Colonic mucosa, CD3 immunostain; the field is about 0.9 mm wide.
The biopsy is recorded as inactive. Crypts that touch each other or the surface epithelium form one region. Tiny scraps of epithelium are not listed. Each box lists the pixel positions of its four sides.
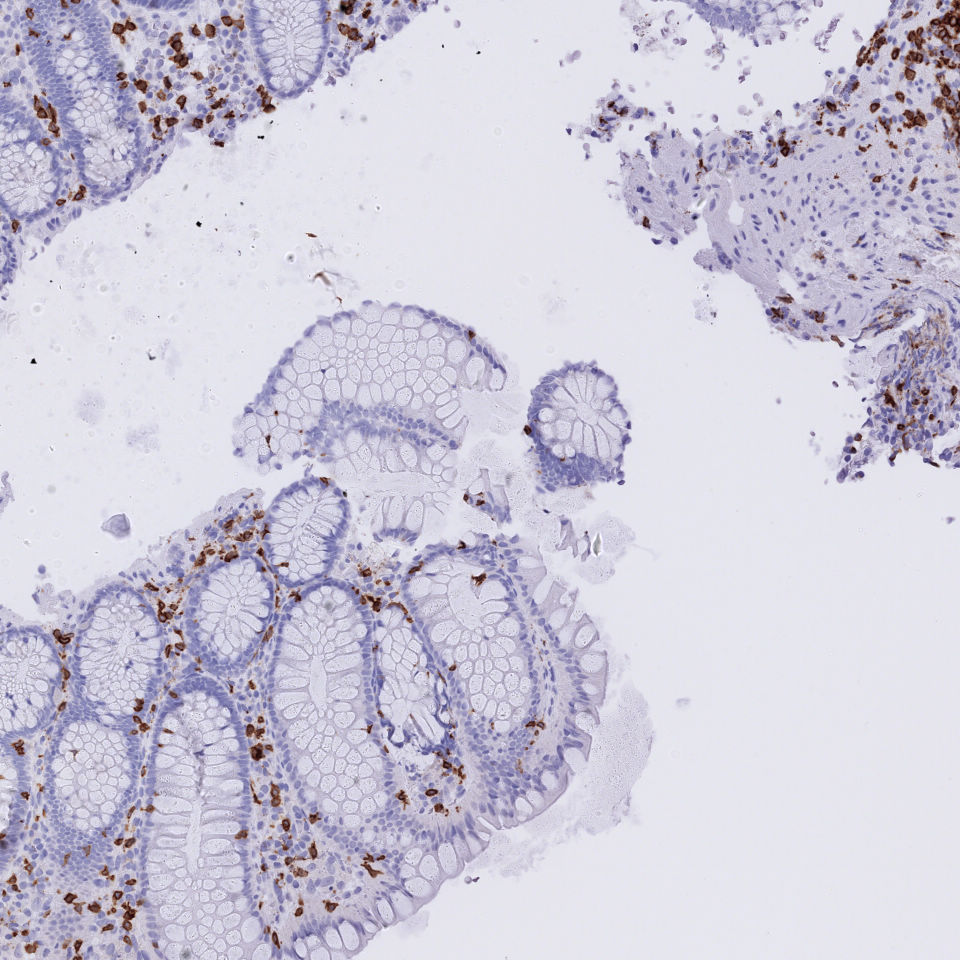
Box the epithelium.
left=0, top=70, right=66, bottom=226
left=20, top=0, right=150, bottom=205
left=117, top=0, right=200, bottom=13
left=244, top=0, right=333, bottom=102
left=682, top=0, right=810, bottom=43
left=135, top=299, right=632, bottom=959
left=0, top=624, right=63, bottom=884
left=40, top=580, right=171, bottom=893
left=40, top=904, right=89, bottom=943
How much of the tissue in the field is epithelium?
About 55%.